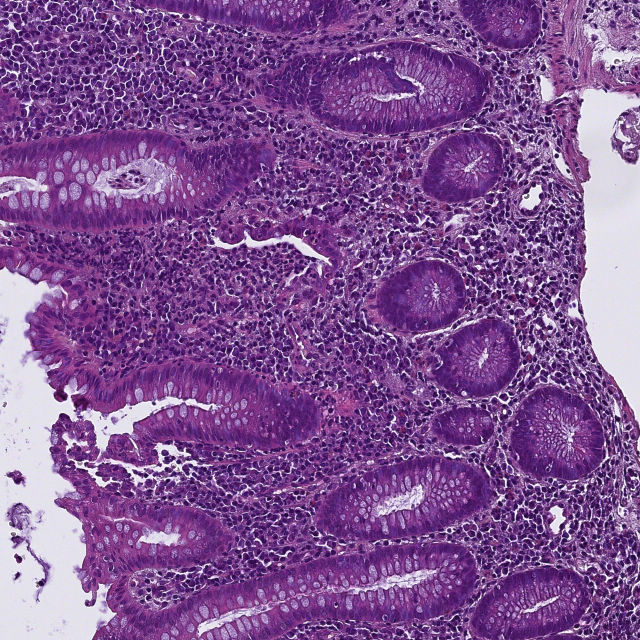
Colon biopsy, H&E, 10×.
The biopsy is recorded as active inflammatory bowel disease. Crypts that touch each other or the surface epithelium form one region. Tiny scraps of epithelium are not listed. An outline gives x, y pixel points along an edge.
Epithelium makes up about 40% of the tissue, in 13 regions, 5 cut by the border.
Epithelium:
134,0 148,8 277,35 342,28 359,12 352,0
491,89 488,75 469,59 401,39 358,60 343,52 305,53 258,82 259,93 274,107 308,110 350,134 385,136 464,120 480,110
458,1 466,21 495,46 519,50 530,46 540,33 542,14 536,0
0,247 0,271 43,282 49,290 26,316 25,333 59,401 101,414 167,397 181,401 137,422 130,433 112,435 104,452 88,420 74,421 62,412 48,428 50,457 73,488 54,501 82,522 86,556 75,570 85,592 92,592 85,604 93,605 104,588 113,614 91,639 273,639 314,620 422,623 466,602 478,575 469,551 454,543 413,542 208,588 165,610 139,604 130,591 134,573 199,564 224,551 232,538 198,510 134,499 132,475 105,460 147,466 157,460 157,444 259,449 301,442 317,432 320,408 296,388 189,360 126,377 102,374 67,343 94,316 75,272 28,250
0,222 88,232 189,222 276,159 262,142 195,146 158,130 0,147; excluding 172,175 157,193 129,196 119,192 107,193 98,188 100,177 135,162 158,162
341,260 338,245 329,230 329,223 326,219 300,217 280,224 267,222 258,227 231,225 222,221 216,226 215,236 226,243 237,243 244,238 261,242 267,239 294,236 327,259 327,263 322,268 321,273 318,274 313,268 308,268 302,275 295,276 290,280 289,283 294,289 302,286 324,287 331,280
495,138 466,131 445,140 428,161 422,179 425,192 441,202 457,204 490,191 504,171 503,153
453,267 438,260 422,260 398,272 379,290 376,314 385,326 402,334 433,332 449,326 461,315 467,301 465,284
510,326 489,318 454,334 431,359 435,381 455,395 470,398 487,397 502,390 521,363 520,349
494,495 487,478 459,459 411,457 365,472 334,491 318,512 318,523 353,541 415,538 473,515
432,423 436,436 457,446 475,446 488,440 495,426 489,412 478,407 455,407 439,415
544,386 514,418 511,445 521,470 540,479 581,479 605,456 603,428 580,397
585,581 573,570 554,567 509,576 481,600 471,627 485,639 583,639 561,631 575,625 590,603